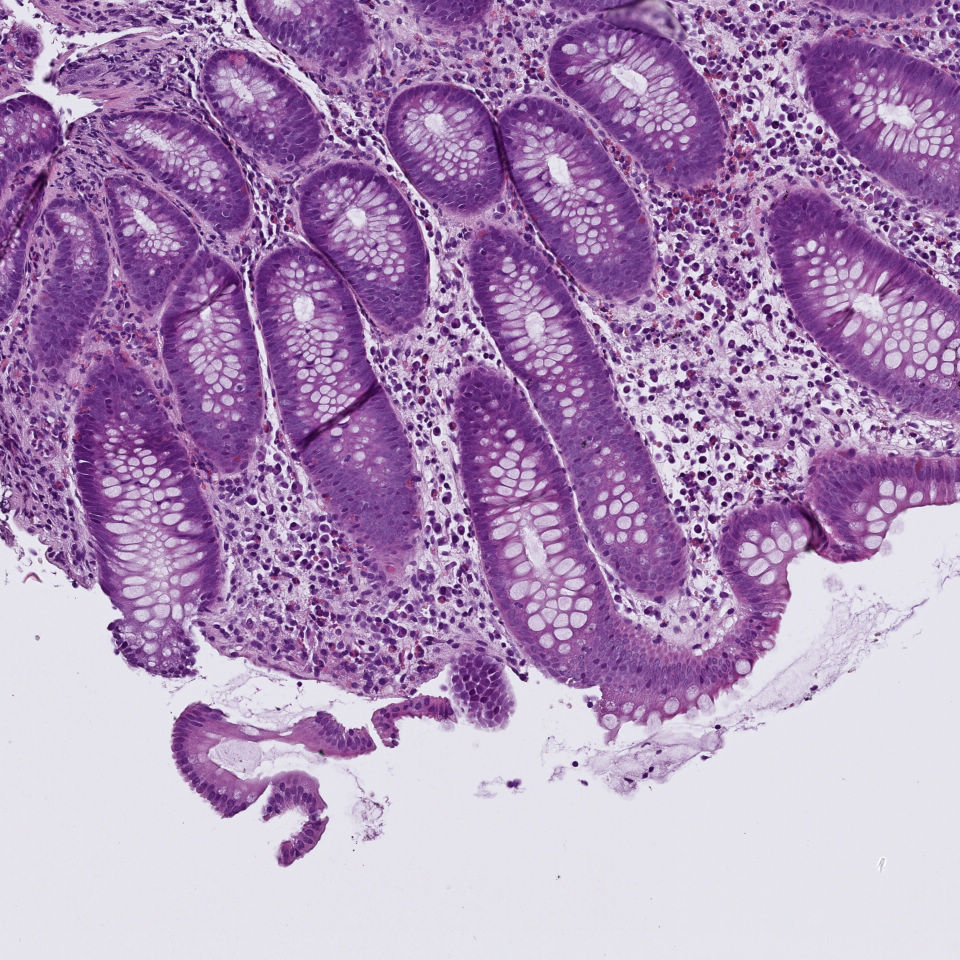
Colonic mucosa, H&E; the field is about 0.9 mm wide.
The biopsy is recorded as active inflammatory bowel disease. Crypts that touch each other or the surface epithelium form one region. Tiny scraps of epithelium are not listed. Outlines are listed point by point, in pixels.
Epithelium makes up about 55% of the tissue, in 19 regions, 9 cut by the border.
Epithelium:
37,95 23,95 0,104 0,201 10,178 21,166 47,156 62,140 59,116 51,104
105,109 101,125 124,155 217,231 233,234 245,228 253,210 247,183 232,153 212,132 168,111 133,110 114,102
214,54 202,72 202,85 211,109 225,126 272,167 293,166 311,157 323,130 310,99 298,85 248,50 226,49
244,0 252,24 274,46 343,77 365,66 370,36 355,0
394,101 385,124 388,148 434,207 475,216 498,200 509,178 552,254 587,288 610,300 646,289 656,258 647,217 573,114 548,99 526,97 495,121 471,92 448,83 420,84; excluding 550,156 555,155 565,161 569,175 568,184 560,183 552,176 548,164 548,158
402,0 418,19 434,31 458,31 482,24 494,1
547,0 609,14 554,44 549,69 561,90 661,183 683,189 713,179 726,150 719,108 680,48 635,18 647,0; excluding 612,68 624,68 641,75 646,80 647,86 645,91 638,93 634,89 624,85 612,73
804,46 806,91 851,155 930,210 959,216 959,84 861,39; excluding 879,106 882,105 889,107 891,109 894,109 897,107 906,107 914,122 909,127 894,120 890,122 886,122 878,112
803,0 822,2 841,12 887,19 920,13 937,0
28,188 18,190 0,212 0,324 14,311 26,279 28,241 38,217
71,197 56,198 45,211 55,253 32,330 33,360 55,371 65,368 78,353 91,316 105,297 111,254 98,218 84,202
111,177 107,207 134,303 151,316 172,292 162,354 181,421 223,471 243,470 257,446 267,393 242,280 221,257 199,251 196,230 163,194 126,175
338,162 300,190 301,226 313,248 292,245 263,262 256,308 281,423 342,529 394,578 416,549 421,478 368,360 351,291 379,324 407,334 424,318 430,257 395,185 368,165
491,226 468,249 484,323 549,427 602,559 641,597 670,598 687,579 688,544 650,453 555,273 514,232
783,196 768,235 805,328 904,412 959,426 959,297 825,193; excluding 854,301 858,296 869,295 872,297 876,296 882,308 883,314 880,317 872,316 868,312 856,309 854,307
111,352 82,377 76,485 100,586 121,613 113,640 134,668 181,678 196,660 193,628 223,595 219,534 152,383
456,381 460,476 495,601 538,669 574,689 598,688 597,718 611,736 623,723 664,722 712,706 776,645 792,594 788,565 800,555 871,560 900,514 959,503 959,457 825,451 810,464 808,482 832,532 799,504 737,510 717,550 737,605 715,624 721,633 710,648 685,647 616,609 564,470 516,387 484,368; excluding 525,528 532,530 538,538 538,541 542,545 545,557 544,564 541,567 536,567 528,556 527,553 528,546 526,543 526,537 524,532
190,705 177,720 172,734 172,751 180,773 192,789 226,817 245,811 267,790 269,793 261,808 265,820 288,811 300,813 304,818 300,830 284,841 277,853 277,861 283,866 309,853 325,831 326,803 317,780 299,770 265,778 238,777 212,758 212,750 225,740 254,744 277,741 302,745 327,757 351,759 377,748 366,727 347,728 321,710 282,730 268,730 230,722 222,711 203,702
504,670 487,653 468,649 453,661 449,673 451,699 408,696 377,710 371,719 373,729 382,744 391,747 399,737 398,723 404,718 453,722 464,717 483,729 501,726 516,703